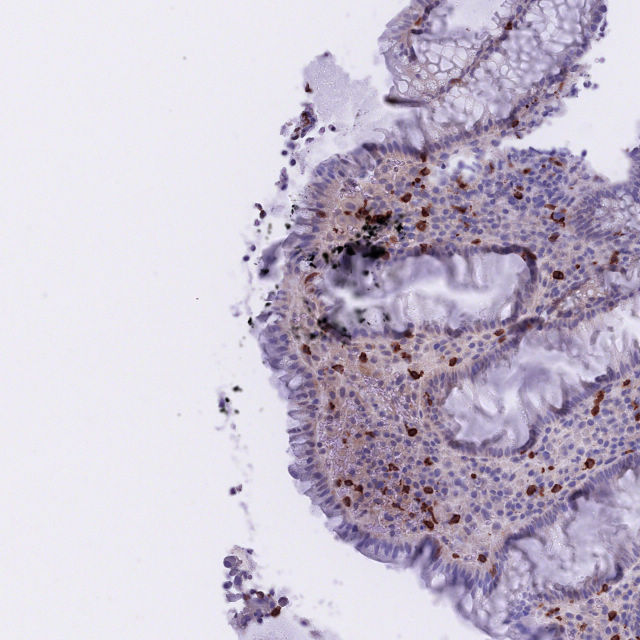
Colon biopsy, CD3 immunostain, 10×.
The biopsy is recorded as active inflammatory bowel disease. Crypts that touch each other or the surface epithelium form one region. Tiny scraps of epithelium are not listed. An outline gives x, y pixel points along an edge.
Epithelium makes up about 50% of the tissue, in 1 region, 1 cut by the border.
Epithelium:
(412, 0) (378, 39) (391, 83) (385, 100) (405, 111) (311, 171) (287, 236) (262, 255) (259, 278) (277, 284) (249, 332) (288, 406) (288, 471) (339, 541) (417, 571) (425, 588) (493, 639) (568, 639) (545, 614) (607, 591) (639, 560) (639, 508) (631, 502) (639, 495) (639, 452) (509, 533) (485, 563) (453, 557) (431, 534) (386, 535) (352, 516) (318, 438) (321, 388) (292, 334) (299, 300) (343, 342) (458, 340) (507, 328) (490, 351) (436, 370) (420, 389) (425, 416) (447, 446) (497, 460) (525, 455) (548, 427) (639, 369) (638, 338) (613, 324) (619, 311) (639, 318) (639, 137) (626, 179) (582, 193) (570, 212) (573, 232) (610, 246) (610, 261) (576, 286) (574, 303) (551, 321) (520, 321) (539, 270) (518, 245) (447, 241) (389, 254) (354, 244) (324, 253) (344, 187) (385, 161) (451, 152) (559, 100) (606, 13) (603, 0) (509, 0) (493, 35) (450, 30) (449, 0); excluding (522, 357) (526, 354) (539, 350) (543, 350) (552, 354) (554, 360) (556, 361) (564, 361) (570, 367) (578, 369) (579, 371) (576, 376) (573, 376) (569, 372) (562, 368) (554, 370) (540, 361) (533, 361) (532, 360) (523, 361); excluding (416, 286) (436, 280) (442, 280) (447, 288) (455, 292) (480, 294) (493, 292) (494, 295) (488, 304) (476, 309) (468, 310) (465, 309) (456, 300) (442, 293) (430, 294) (417, 288); excluding (541, 1) (548, 0) (553, 3) (553, 7) (556, 10) (557, 17) (559, 21) (559, 26) (558, 27) (559, 31) (558, 32) (544, 32) (543, 31) (541, 32) (538, 29) (533, 27) (534, 22) (546, 24) (548, 22) (548, 19) (544, 14) (543, 9) (540, 6)